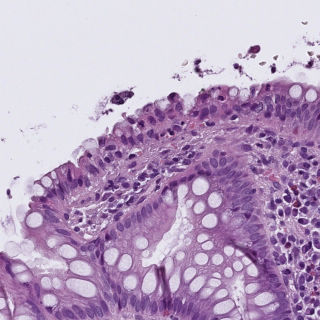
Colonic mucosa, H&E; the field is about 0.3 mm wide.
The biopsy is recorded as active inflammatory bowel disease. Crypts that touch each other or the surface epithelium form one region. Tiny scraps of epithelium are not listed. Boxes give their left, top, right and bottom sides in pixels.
Epithelium:
left=0, top=79, right=319, bottom=319
Epithelium makes up about 65% of the tissue, in 1 region, 1 cut by the border.